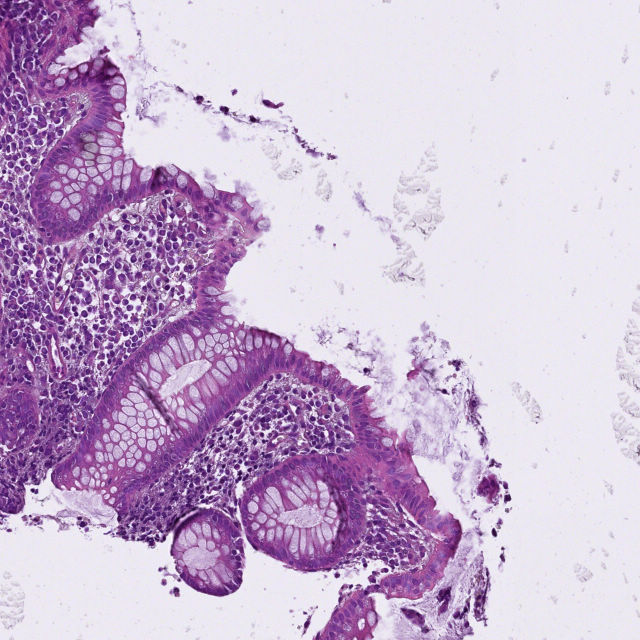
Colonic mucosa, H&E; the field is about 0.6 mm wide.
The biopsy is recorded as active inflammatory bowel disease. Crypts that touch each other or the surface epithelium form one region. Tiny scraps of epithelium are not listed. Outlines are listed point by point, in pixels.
Epithelium makes up about 40% of the tissue, in 3 regions, 2 cut by the border.
Epithelium:
58,0 68,19 39,50 38,89 45,98 82,94 88,109 36,176 31,205 41,237 53,245 70,241 113,210 159,193 183,197 210,231 229,223 234,228 198,280 196,306 153,336 114,375 76,450 56,467 51,480 60,490 93,493 123,520 144,488 184,462 270,376 289,374 322,389 350,413 354,454 288,459 247,488 240,516 255,549 300,571 324,570 358,544 367,520 365,485 375,477 434,536 434,546 420,569 392,574 355,592 314,639 373,639 381,619 373,595 412,601 430,592 458,549 462,527 452,514 436,508 413,461 408,433 399,434 387,424 367,385 354,384 336,366 313,359 277,334 239,322 227,311 226,277 242,257 236,236 241,231 251,237 267,232 268,220 238,190 204,186 177,166 142,166 124,149 122,114 128,91 119,68 103,51 77,64 65,60 66,50 81,44 99,16 95,1; excluding 200,362 199,376 193,382 188,383 168,396 163,397 161,395 162,387 171,376 172,369 178,373 192,362
24,391 12,391 0,399 0,444 10,448 24,447 33,439 39,427 36,401
203,508 176,528 170,554 176,573 187,585 223,597 234,593 243,581 245,545 227,516